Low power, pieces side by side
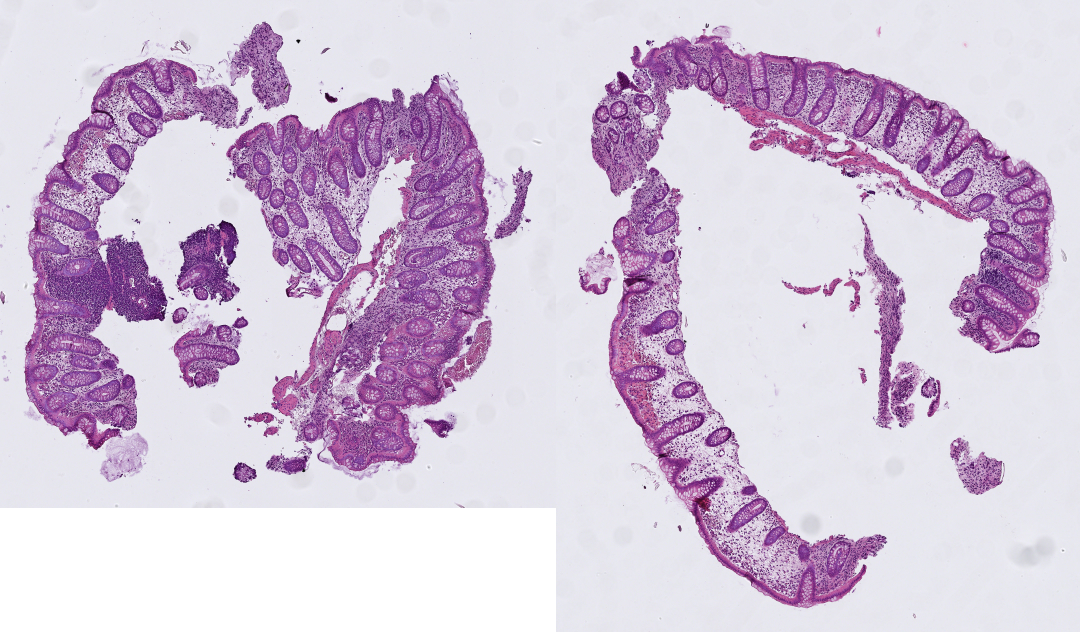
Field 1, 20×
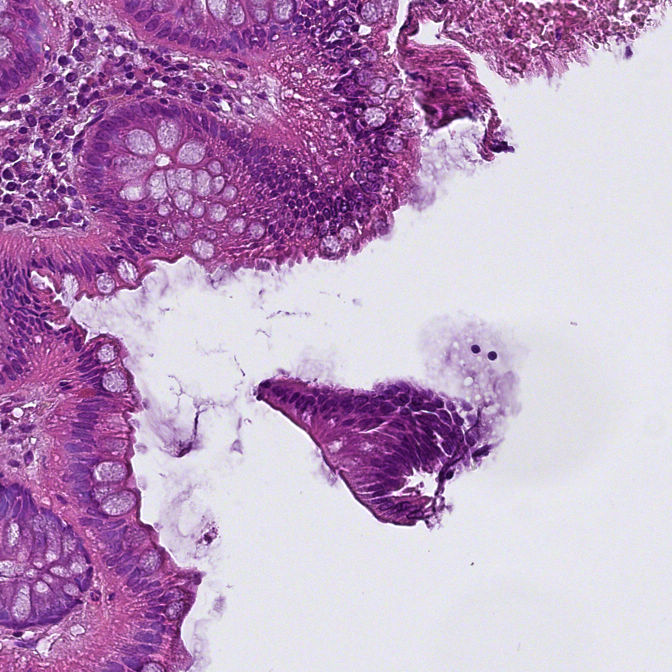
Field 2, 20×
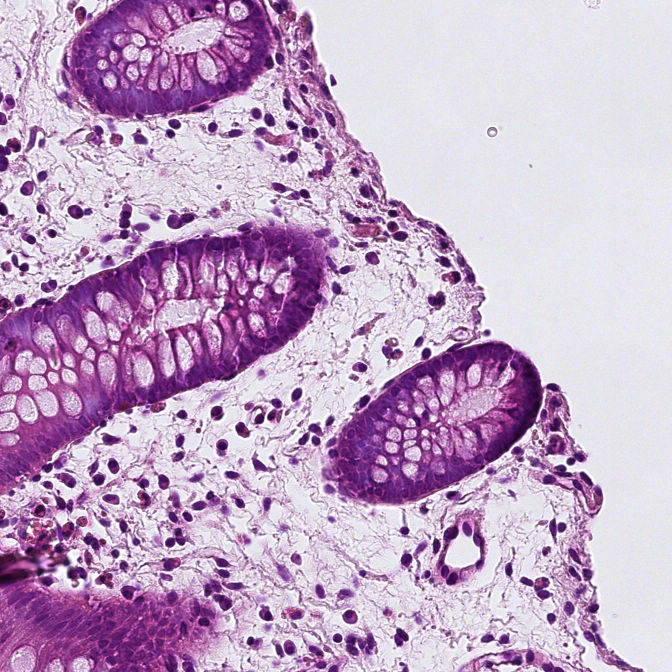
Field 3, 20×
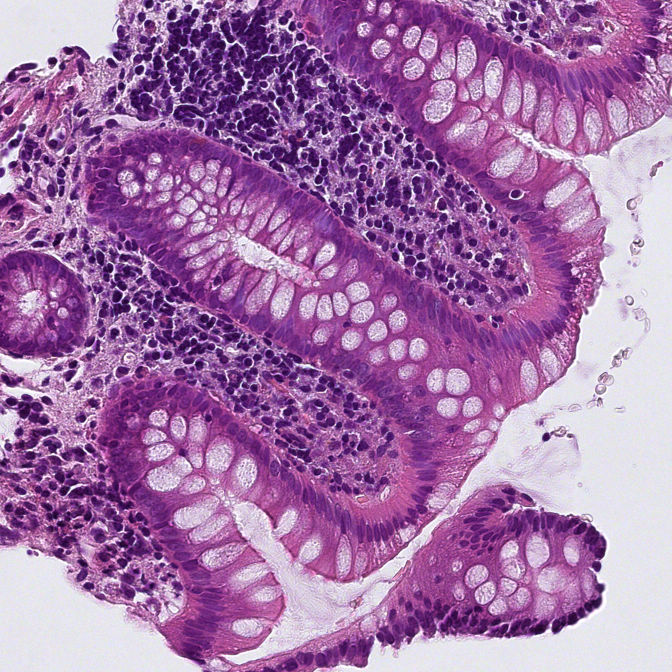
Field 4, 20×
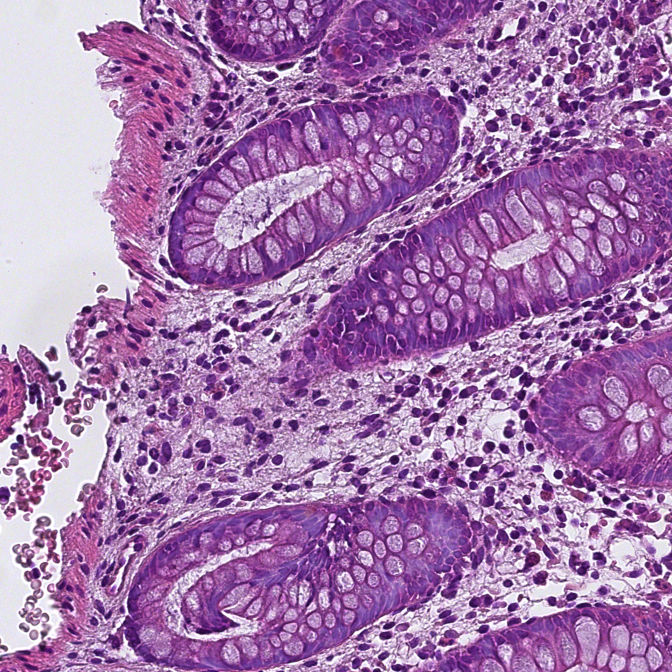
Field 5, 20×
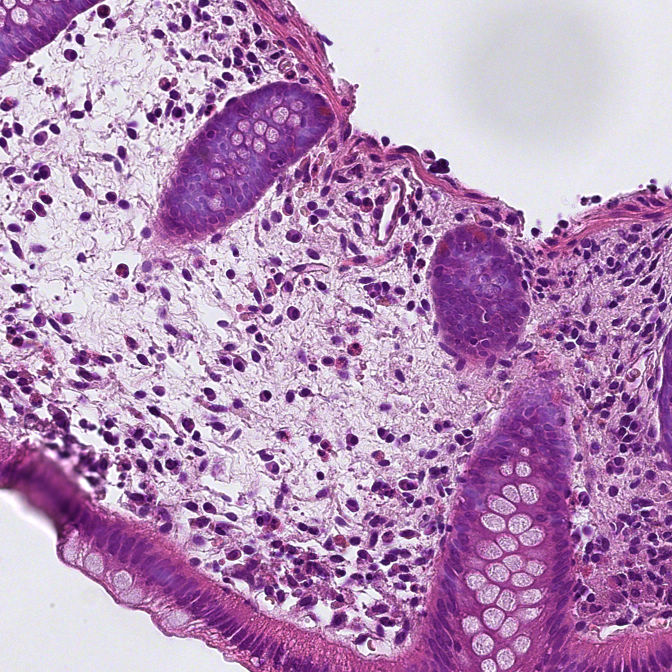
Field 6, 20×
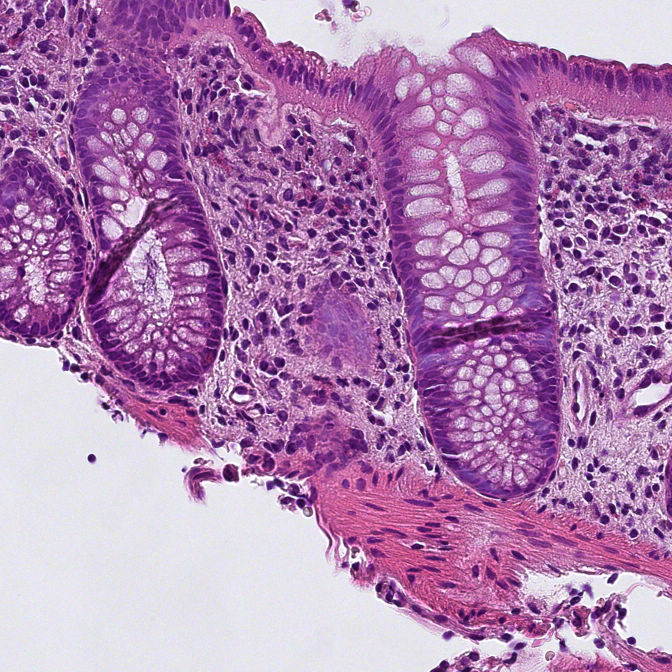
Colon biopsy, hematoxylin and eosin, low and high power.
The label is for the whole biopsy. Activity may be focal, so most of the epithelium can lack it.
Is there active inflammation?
Inactive: the epithelium is free of neutrophils.